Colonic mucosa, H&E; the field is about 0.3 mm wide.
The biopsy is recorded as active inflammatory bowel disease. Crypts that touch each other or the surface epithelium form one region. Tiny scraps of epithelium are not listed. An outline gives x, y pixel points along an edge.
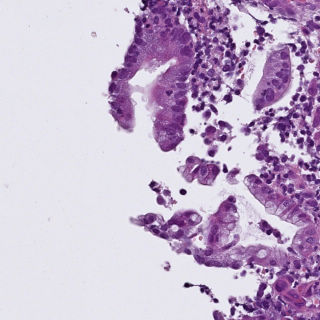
Epithelium:
155,2 135,29 121,67 112,74 109,94 112,108 122,117 132,117 134,89 130,81 140,70 166,65 153,83 149,103 153,108 154,139 161,150 169,152 185,136 194,44 167,6
286,49 273,50 267,56 252,98 252,104 258,110 273,105 290,89 294,67
319,240 315,224 303,205 256,175 247,178 250,193 269,213 296,227 285,248 241,244 240,215 233,198 220,205 209,217 206,227 201,225 198,213 193,210 177,212 167,220 155,213 142,215 136,220 137,225 160,239 175,239 178,255 191,256 197,264 209,268 235,269 250,265 285,269 304,263
186,160 183,174 190,182 197,180 202,185 209,185 217,178 221,171 219,165 215,161 210,162 195,156 190,156
Epithelium makes up about 35% of the tissue, in 4 regions, 1 cut by the border.